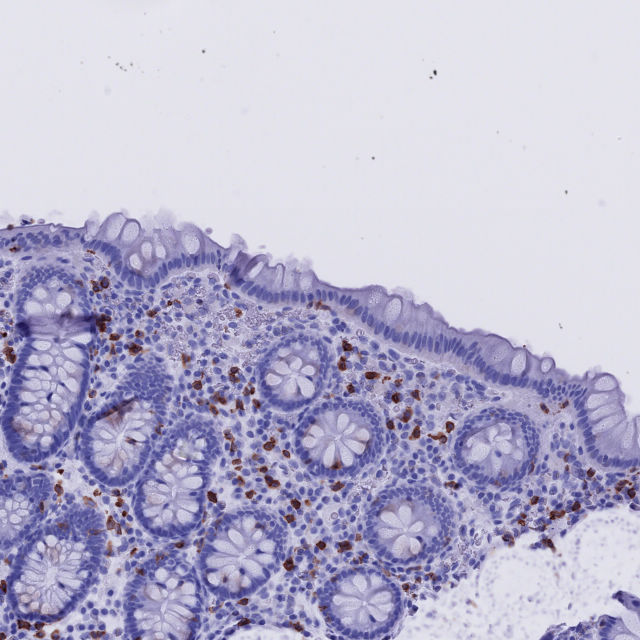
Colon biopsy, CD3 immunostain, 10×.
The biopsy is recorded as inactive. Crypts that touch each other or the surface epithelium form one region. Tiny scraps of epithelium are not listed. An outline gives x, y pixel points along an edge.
Epithelium makes up about 50% of the tissue, in 10 regions, 6 cut by the border.
Epithelium:
0,229 0,257 85,251 101,257 136,289 154,289 186,271 214,270 260,303 337,313 405,353 524,394 528,406 488,407 470,415 458,431 456,467 478,488 508,487 526,479 541,456 549,417 560,414 571,418 595,465 639,470 639,414 629,417 614,376 601,371 571,375 548,355 478,328 456,328 407,295 379,285 335,286 295,262 272,265 269,256 251,255 238,243 225,247 190,222 179,229 163,222 147,230 138,220 115,212 101,223 88,220 81,227
55,262 27,268 16,291 22,346 1,426 7,450 23,464 50,458 69,438 98,339 88,288
148,360 88,419 81,457 104,484 136,480 133,509 141,526 153,536 177,538 202,522 221,435 206,419 185,421 163,434 172,377 162,361; excluding 144,423 140,427 130,427 126,430 126,436 120,449 116,449 109,454 107,454 102,449 99,451 97,451 95,449 94,443 96,441 100,441 104,444 115,443 116,442 116,437 112,432 115,431 120,433 128,423 135,420 139,420
312,333 282,339 258,363 260,393 273,407 294,411 316,400 324,389 334,357 327,344; excluding 293,373 297,373 313,384 314,391 310,396 304,396 299,388 297,388 293,393 289,394 286,391 285,385
13,475 0,482 0,550 20,547 5,584 8,603 21,619 56,623 108,574 113,549 105,516 82,503 37,530 53,483 43,474
287,531 259,508 224,514 199,549 202,580 181,556 152,556 124,589 124,622 131,638 196,639 205,604 203,586 236,600 268,585 286,556
362,400 337,399 310,412 294,435 303,465 317,477 337,479 352,477 373,463 384,446 381,416
426,485 388,487 371,503 364,533 378,556 407,566 428,559 451,542 456,532 453,504
343,569 319,593 319,610 327,623 350,639 376,639 393,630 403,611 399,587 382,571 370,567
594,626 594,639 639,639 626,627 620,617 603,615